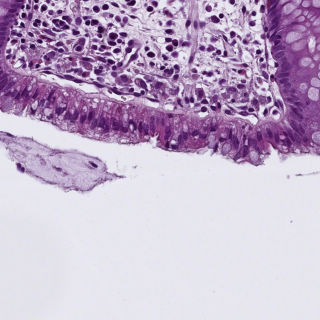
Colon biopsy, H&E, 10×.
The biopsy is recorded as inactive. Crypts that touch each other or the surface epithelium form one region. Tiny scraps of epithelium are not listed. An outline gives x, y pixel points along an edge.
Epithelium:
0,0 0,110 99,142 155,140 170,151 211,150 256,167 272,151 319,155 319,0 265,0 284,109 259,123 173,113 23,74 7,62 6,46 26,0
Epithelium makes up about 40% of the tissue, in 1 region, 1 cut by the border.